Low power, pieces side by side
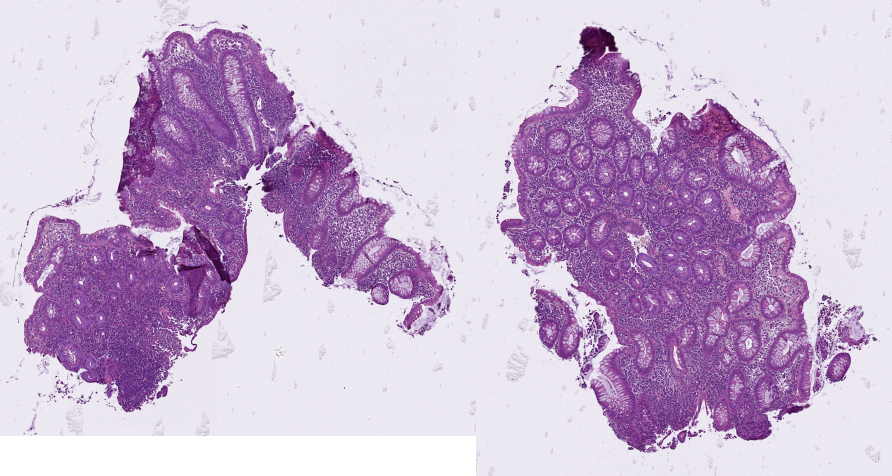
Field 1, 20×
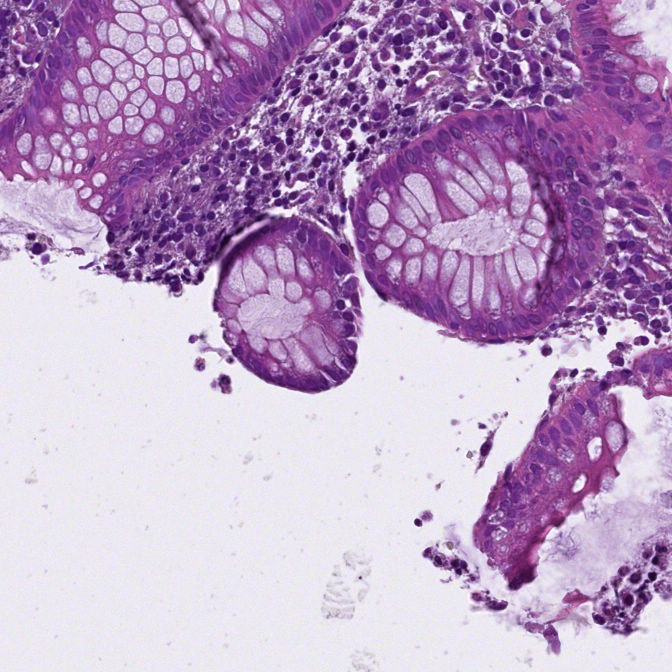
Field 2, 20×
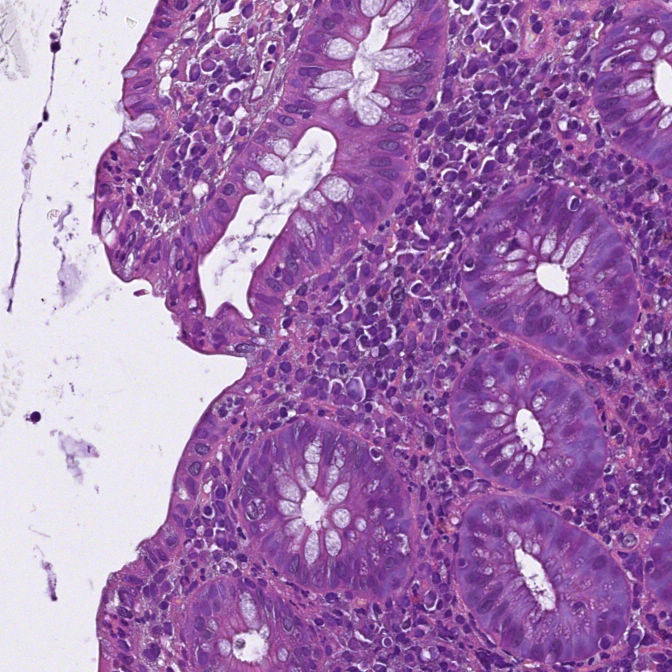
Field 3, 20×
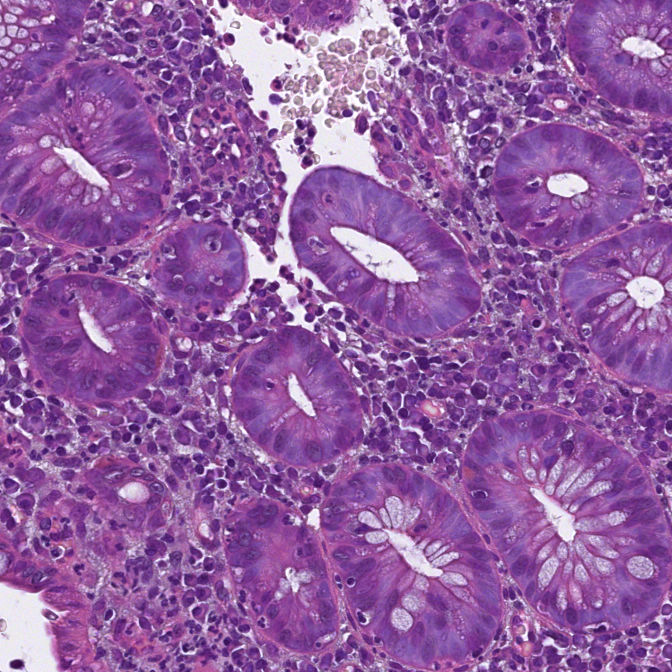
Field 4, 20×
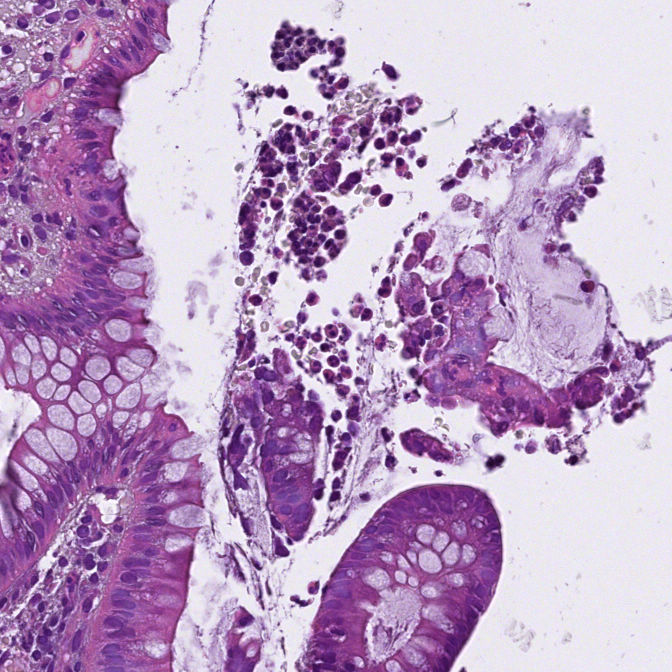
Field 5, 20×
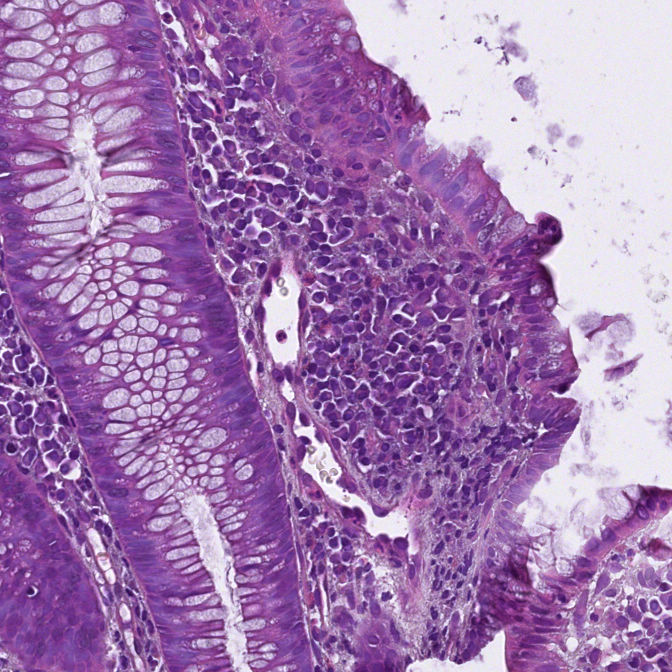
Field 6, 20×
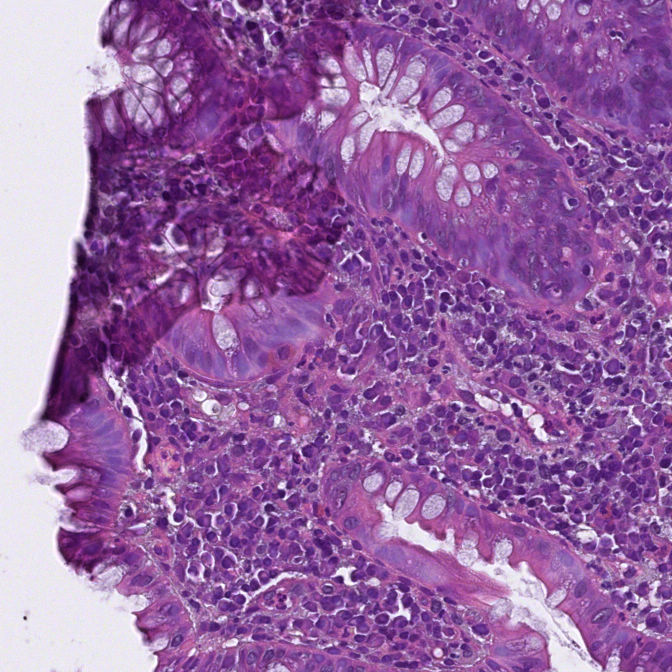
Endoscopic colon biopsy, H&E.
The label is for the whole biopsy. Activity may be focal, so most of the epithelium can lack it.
Inflammatory bowel disease, active.